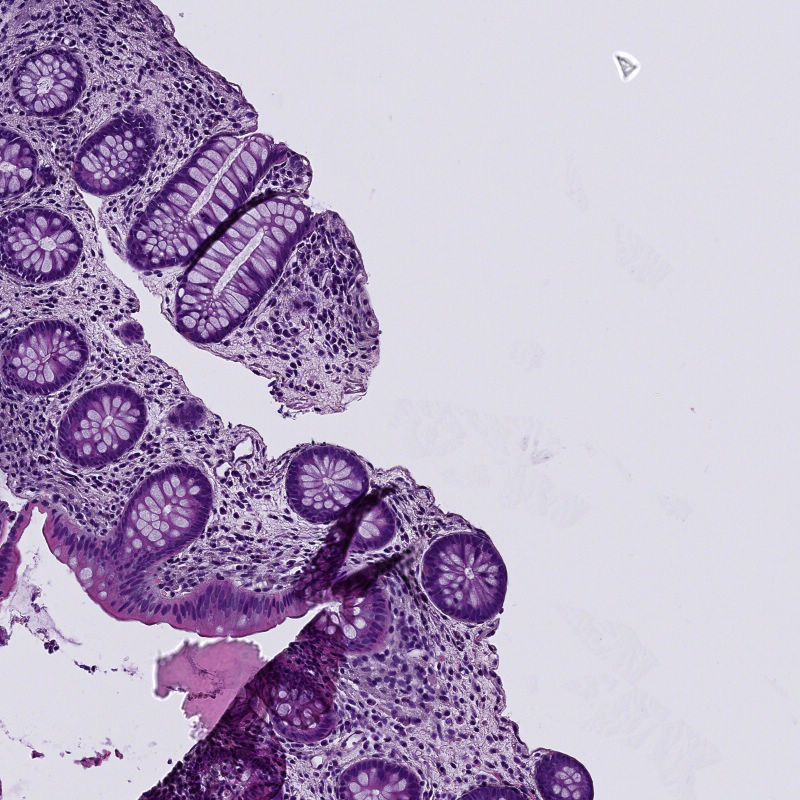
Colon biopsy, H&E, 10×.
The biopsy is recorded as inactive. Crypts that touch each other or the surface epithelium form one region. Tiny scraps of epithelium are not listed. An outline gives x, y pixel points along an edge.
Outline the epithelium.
0,127 0,200 26,193 34,185 40,161 33,146 23,136
68,48 40,50 25,58 14,72 11,92 28,114 51,119 79,100 87,75 82,61
151,114 129,110 82,145 72,169 72,177 81,190 98,198 108,197 138,182 158,146 159,129
18,209 0,219 0,267 34,285 69,276 84,248 76,226 66,216 43,206
261,133 224,131 208,139 137,216 126,240 134,268 183,269 176,327 204,346 250,317 314,223 294,192 250,198 292,153
65,320 38,321 6,345 1,372 9,385 40,397 60,390 77,377 88,361 90,350 80,331
121,325 119,333 127,341 133,343 143,339 145,331 140,323 126,322
397,519 371,490 369,475 354,454 335,445 308,449 291,463 285,490 299,516 316,525 332,525 310,572 292,588 274,593 245,590 209,575 190,594 168,598 156,588 155,569 200,535 215,501 210,481 197,467 175,464 151,475 106,536 81,528 50,498 32,498 18,511 0,501 0,614 17,584 19,543 36,510 45,516 42,534 51,552 113,618 166,624 208,638 242,638 319,606 300,634 305,647 319,653 368,654 386,642 388,596 372,568 348,574 343,567 350,553 387,545 395,536
132,388 100,386 69,408 57,436 57,445 69,461 85,469 100,468 133,448 147,425 148,411 142,396
206,411 203,406 196,402 184,403 168,414 168,423 182,430 194,429 205,420
447,535 425,555 427,593 452,618 475,624 488,621 502,608 506,596 506,565 487,538 468,532
189,770 195,799 284,799 277,770 250,746 212,746 198,755
229,710 237,724 257,737 305,744 329,735 337,720 331,695 313,675 282,660 263,668
336,786 338,799 420,799 422,795 419,780 413,771 403,765 378,759 360,761 351,766
538,762 535,783 543,799 594,799 593,780 579,761 554,752
461,798 461,799 528,799 523,797 513,789 506,788 499,785 481,786 469,792
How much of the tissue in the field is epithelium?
About 40%.